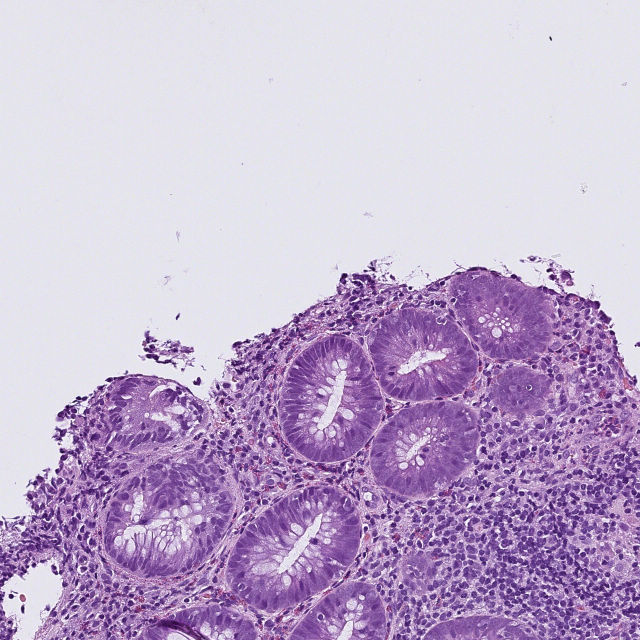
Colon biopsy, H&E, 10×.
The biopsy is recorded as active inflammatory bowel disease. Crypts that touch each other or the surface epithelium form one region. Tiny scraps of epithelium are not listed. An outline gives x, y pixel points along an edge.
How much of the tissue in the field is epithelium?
About 35%.
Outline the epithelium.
105,428 116,446 129,451 146,450 195,432 205,414 194,396 180,385 157,376 138,376 125,381 112,394
340,334 320,338 293,362 279,399 285,437 316,462 353,455 381,417 383,402 367,356; excluding 344,372 345,379 340,403 331,422 325,428 320,429 316,419 321,418 324,414 333,394 336,378 341,372
377,326 369,350 390,396 414,402 450,397 475,377 476,353 460,329 440,316 405,308
453,282 458,315 488,356 518,361 546,349 553,333 553,309 541,290 497,273 467,272
542,374 524,367 504,372 493,384 490,396 496,405 512,415 532,413 543,405 551,389
200,449 160,458 113,500 104,546 123,569 149,579 180,575 202,564 224,537 235,500 218,465
345,492 313,485 290,493 249,526 233,548 226,573 241,600 269,613 291,607 348,569 362,524; excluding 320,516 321,517 321,523 318,531 313,537 311,537 309,539 308,544 305,549 291,565 292,570 291,571 286,570 281,573 279,573 278,572 278,568 280,566 283,559 294,548 295,544 302,537 307,529 314,523 315,519 318,516
474,412 460,403 430,403 402,410 373,443 370,465 377,482 417,497 453,481 476,453 479,435
258,635 244,616 210,605 174,613 152,624 136,639 171,639 172,635 186,639 257,639
385,610 369,584 349,583 323,599 289,639 337,639 349,621 346,639 387,639
424,638 537,639 535,636 529,634 523,628 504,617 488,615 475,615 471,617 463,617 450,622 444,622 433,628